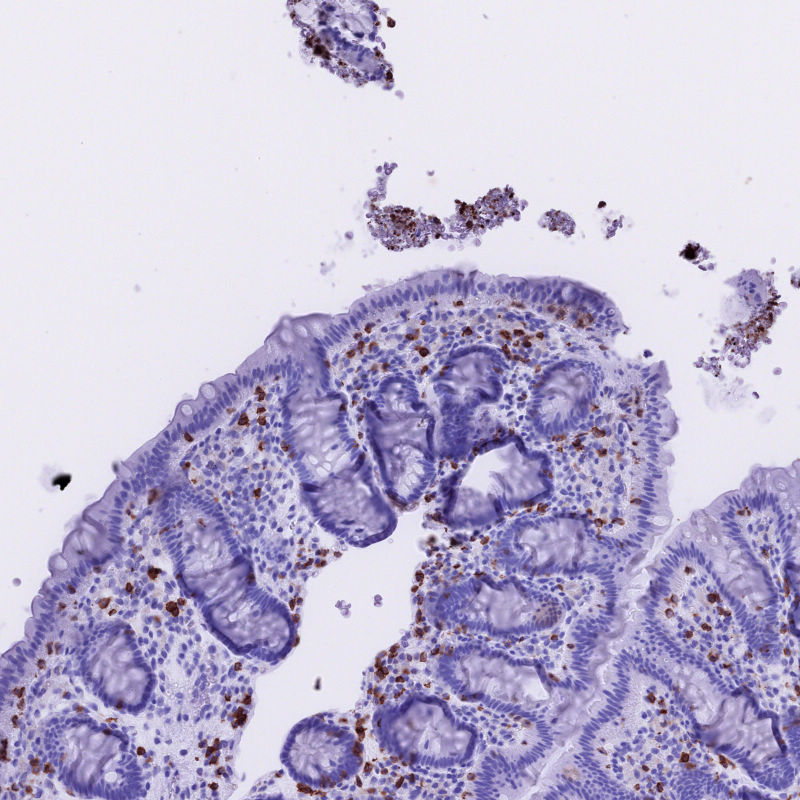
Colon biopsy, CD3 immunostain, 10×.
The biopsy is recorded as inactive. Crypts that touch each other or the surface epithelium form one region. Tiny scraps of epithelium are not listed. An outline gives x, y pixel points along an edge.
Epithelium:
(322, 0) (316, 10) (316, 18) (324, 40) (350, 66) (370, 78) (383, 78) (389, 63) (375, 46) (382, 26) (377, 3) (373, 0)
(615, 302) (560, 275) (438, 267) (366, 293) (343, 312) (281, 319) (234, 371) (203, 383) (195, 396) (176, 405) (161, 431) (114, 466) (114, 478) (102, 496) (82, 511) (61, 548) (48, 559) (49, 574) (31, 601) (23, 635) (0, 655) (0, 799) (12, 706) (47, 664) (74, 600) (122, 557) (128, 521) (139, 510) (151, 513) (151, 529) (179, 589) (229, 651) (275, 665) (298, 646) (297, 619) (260, 584) (221, 502) (179, 466) (187, 447) (224, 424) (251, 397) (279, 385) (280, 445) (295, 472) (302, 503) (324, 532) (359, 549) (387, 540) (398, 526) (397, 511) (421, 501) (444, 460) (462, 463) (494, 451) (506, 466) (490, 473) (492, 484) (484, 493) (466, 485) (455, 517) (462, 530) (490, 526) (547, 501) (555, 491) (554, 462) (548, 453) (505, 428) (475, 439) (478, 413) (503, 396) (503, 355) (485, 344) (453, 351) (433, 379) (437, 413) (409, 377) (392, 374) (364, 405) (363, 419) (382, 487) (351, 429) (349, 399) (335, 386) (333, 357) (372, 329) (435, 304) (529, 309) (594, 339) (614, 340) (627, 329)
(662, 362) (626, 364) (644, 399) (635, 412) (622, 530) (603, 534) (585, 516) (563, 511) (516, 521) (492, 552) (499, 568) (587, 577) (596, 586) (593, 604) (569, 632) (561, 672) (477, 643) (448, 647) (436, 662) (438, 678) (463, 701) (505, 714) (526, 731) (520, 747) (493, 749) (480, 759) (463, 799) (520, 799) (539, 788) (528, 799) (654, 799) (619, 782) (606, 751) (631, 717) (639, 689) (650, 683) (671, 694) (699, 740) (754, 781) (782, 791) (795, 780) (799, 711) (778, 715) (747, 687) (727, 684) (676, 639) (671, 621) (685, 580) (704, 572) (751, 648) (770, 664) (784, 663) (789, 651) (781, 639) (779, 594) (746, 530) (751, 518) (766, 516) (782, 549) (789, 625) (799, 646) (799, 461) (756, 467) (738, 488) (674, 528) (668, 468) (675, 457) (667, 444) (680, 419) (666, 396) (672, 385)
(601, 364) (592, 359) (568, 358) (538, 377) (531, 389) (527, 417) (539, 437) (562, 440) (577, 433) (601, 396) (606, 377)
(725, 281) (752, 306) (761, 305) (768, 298) (764, 282) (758, 271) (754, 269) (745, 270) (739, 276) (729, 277)
(78, 626) (71, 653) (80, 677) (111, 708) (142, 712) (153, 701) (156, 676) (131, 627) (119, 620)
(427, 599) (435, 625) (493, 638) (541, 632) (557, 625) (565, 614) (565, 605) (516, 579) (496, 580) (488, 575) (447, 585)
(43, 725) (48, 763) (66, 790) (82, 798) (140, 799) (146, 794) (146, 763) (135, 756) (125, 734) (85, 715) (57, 715)
(304, 719) (288, 734) (282, 747) (281, 761) (290, 776) (308, 787) (328, 788) (356, 774) (363, 762) (363, 748) (355, 736) (319, 717)
(374, 717) (380, 744) (409, 765) (431, 769) (462, 765) (470, 760) (478, 742) (475, 728) (434, 696) (415, 694)
(675, 784) (678, 799) (775, 799) (748, 788) (735, 789) (694, 760) (681, 766)
Epithelium makes up about 55% of the tissue, in 11 regions, 5 cut by the border.